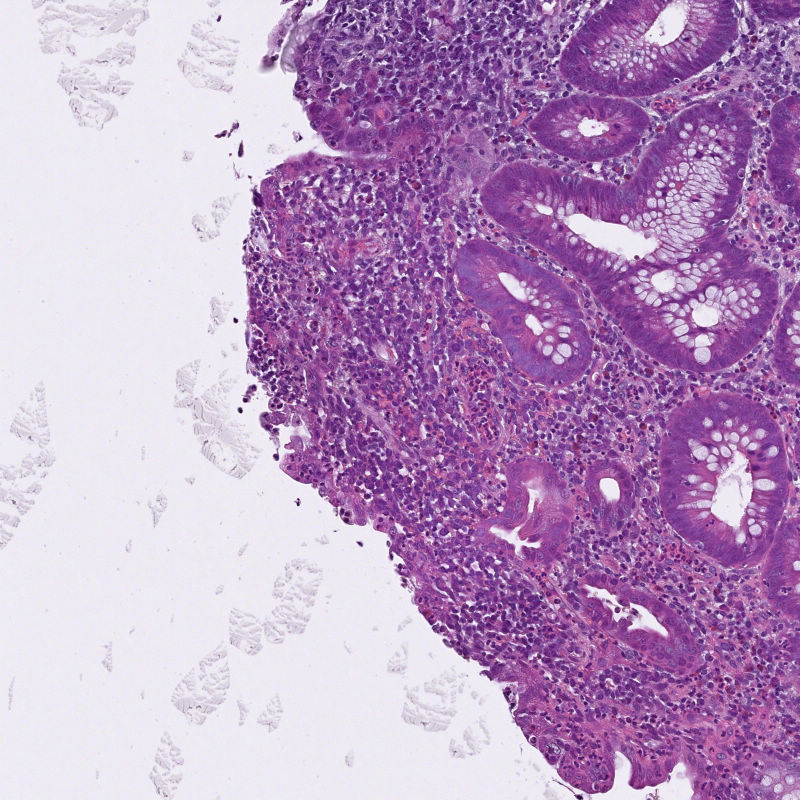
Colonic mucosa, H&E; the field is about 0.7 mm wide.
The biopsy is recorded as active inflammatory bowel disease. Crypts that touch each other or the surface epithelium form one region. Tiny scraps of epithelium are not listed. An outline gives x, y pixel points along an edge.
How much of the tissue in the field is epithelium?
About 35%.
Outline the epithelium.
(260, 192) (263, 196) (271, 195) (281, 182) (286, 183) (299, 173) (319, 174) (326, 169) (343, 167) (390, 168) (408, 159) (412, 152) (427, 142) (434, 126) (427, 118) (419, 115) (389, 125) (377, 121) (372, 127) (360, 126) (336, 108) (315, 102) (308, 107) (312, 127) (330, 148) (346, 155) (292, 155) (278, 166) (274, 175) (262, 182)
(485, 185) (487, 213) (582, 279) (665, 365) (712, 373) (766, 334) (777, 277) (729, 237) (755, 133) (738, 96) (681, 114) (621, 184) (518, 163); excluding (692, 303) (696, 302) (702, 305) (716, 308) (720, 312) (718, 321) (711, 326) (698, 325) (692, 317) (694, 309); excluding (567, 220) (574, 214) (582, 214) (593, 221) (623, 225) (654, 237) (658, 246) (643, 258) (629, 260) (587, 241) (568, 225)
(734, 0) (612, 0) (591, 15) (559, 66) (592, 94) (549, 104) (531, 125) (537, 141) (582, 163) (630, 151) (649, 119) (627, 99) (660, 93) (721, 58) (739, 32); excluding (683, 4) (686, 7) (686, 23) (681, 33) (666, 44) (660, 45) (650, 42) (645, 35) (662, 12) (671, 5)
(747, 0) (753, 13) (766, 21) (786, 22) (799, 16) (799, 0)
(799, 93) (773, 109) (770, 126) (774, 143) (768, 156) (773, 196) (799, 218)
(465, 244) (454, 262) (458, 287) (493, 319) (514, 364) (552, 388) (580, 378) (592, 360) (594, 343) (578, 302) (561, 279) (489, 242)
(799, 282) (783, 310) (773, 351) (773, 364) (779, 375) (786, 382) (798, 387)
(527, 458) (509, 468) (502, 511) (477, 524) (473, 536) (484, 549) (517, 565) (549, 565) (562, 555) (572, 500) (552, 466)
(605, 458) (588, 469) (585, 490) (595, 517) (606, 526) (615, 527) (635, 508) (635, 492) (626, 467)
(696, 397) (672, 414) (663, 439) (663, 511) (680, 535) (722, 564) (765, 559) (764, 595) (799, 622) (799, 517) (778, 524) (791, 486) (782, 432) (762, 406) (740, 395); excluding (736, 452) (746, 460) (746, 471) (750, 475) (751, 498) (739, 524) (733, 526) (721, 520) (711, 510) (719, 479) (734, 463)
(576, 583) (574, 606) (603, 631) (672, 671) (687, 670) (699, 659) (702, 649) (688, 628) (654, 596) (600, 572); excluding (633, 606) (638, 605) (646, 609) (656, 619) (658, 623) (666, 630) (667, 633) (663, 635) (656, 630) (648, 627) (632, 629) (631, 626) (634, 620) (640, 617) (639, 612)
(799, 633) (790, 640) (788, 656) (792, 663) (791, 673) (799, 689)
(557, 769) (563, 780) (591, 794) (604, 793) (612, 787) (616, 765) (614, 759) (617, 752) (622, 753) (631, 764) (629, 780) (631, 786) (636, 789) (655, 786) (670, 779) (669, 773) (673, 767) (681, 762) (686, 766) (686, 775) (692, 787) (691, 799) (712, 799) (708, 770) (696, 754) (687, 750) (680, 750) (659, 757) (632, 743) (627, 737) (615, 730) (610, 730) (605, 736) (606, 743) (599, 764) (587, 768) (576, 768) (563, 763)
(738, 768) (747, 791) (760, 799) (799, 799) (799, 761) (790, 756) (764, 750)